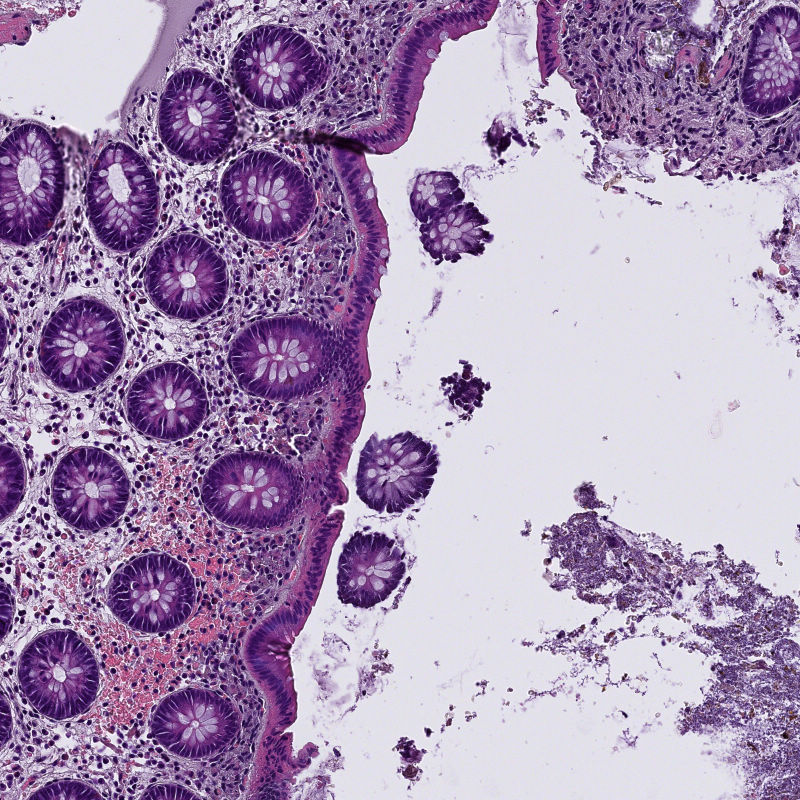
Colon biopsy, H&E, 10×.
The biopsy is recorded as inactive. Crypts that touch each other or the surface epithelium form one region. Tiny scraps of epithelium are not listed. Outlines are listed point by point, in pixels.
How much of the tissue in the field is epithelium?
About 35%.
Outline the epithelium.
40,123 17,127 0,144 0,239 11,246 43,238 69,184 62,147
184,69 169,80 160,98 157,128 171,153 205,165 228,150 238,120 220,82 200,70
500,0 457,0 419,20 393,57 381,119 334,140 334,164 359,235 355,274 342,314 327,323 288,315 260,320 231,346 231,368 249,392 284,403 325,392 332,402 328,435 314,459 295,465 275,453 239,451 216,462 202,484 205,507 230,526 277,531 301,515 309,518 299,572 283,602 250,634 244,648 249,671 267,700 246,799 290,799 297,777 318,755 311,742 298,750 289,728 298,717 291,648 318,600 343,527 340,507 348,499 344,478 362,429 372,374 368,333 391,254 366,155 387,155 406,142 443,44 485,28
267,24 241,39 231,67 241,93 260,109 275,112 295,107 328,78 330,69 293,29
484,132 487,144 492,150 499,154 507,148 512,139 522,146 526,145 516,126 511,125 509,127 510,130 506,131 504,129 505,126 497,117 493,119 491,126
568,0 539,0 536,6 535,49 541,78 546,85 548,83 545,78 559,64 557,34 562,10
792,7 771,8 752,28 740,91 746,108 758,116 778,114 799,98 799,12
113,143 99,154 91,168 85,202 89,224 97,239 106,248 121,254 138,251 151,239 159,221 161,198 155,175 144,156 124,143
179,234 153,252 144,269 145,286 155,306 166,315 194,322 221,307 229,287 227,268 211,244 194,234
253,151 238,159 221,180 220,202 227,220 241,233 262,243 296,236 309,223 315,209 312,185 286,159 265,150
422,172 415,179 409,203 426,251 452,262 481,253 492,240 485,228 488,222 466,201 458,179 447,170
93,297 66,304 52,317 40,342 39,360 44,374 54,385 70,392 84,392 103,384 115,373 126,352 125,334 117,315
179,363 167,362 144,371 132,383 126,399 126,412 134,428 160,442 195,432 208,407 203,385
0,444 1,523 10,517 20,505 27,487 27,475 18,453
84,446 61,460 52,478 52,502 66,523 96,533 111,526 123,514 131,486 116,458 101,449
412,433 372,436 357,466 356,487 369,508 397,514 428,495 439,461 431,445
1,578 0,578 0,644 10,630 15,614 14,600 11,596 8,586
70,629 52,630 37,637 24,650 18,668 22,691 30,703 58,721 76,717 92,707 101,679 93,651
149,554 114,575 107,587 107,604 131,629 158,635 182,626 190,618 196,605 196,586 183,564 165,554
382,533 357,533 344,546 338,561 337,585 345,603 370,608 386,600 404,578 404,555
0,690 0,750 1,750 11,737 13,729 13,716 8,701
189,687 160,704 150,728 166,749 195,761 224,750 239,732 241,717 231,702 215,692
29,799 103,799 93,788 77,780 51,782
141,799 200,799 190,790 175,783 165,783 151,787